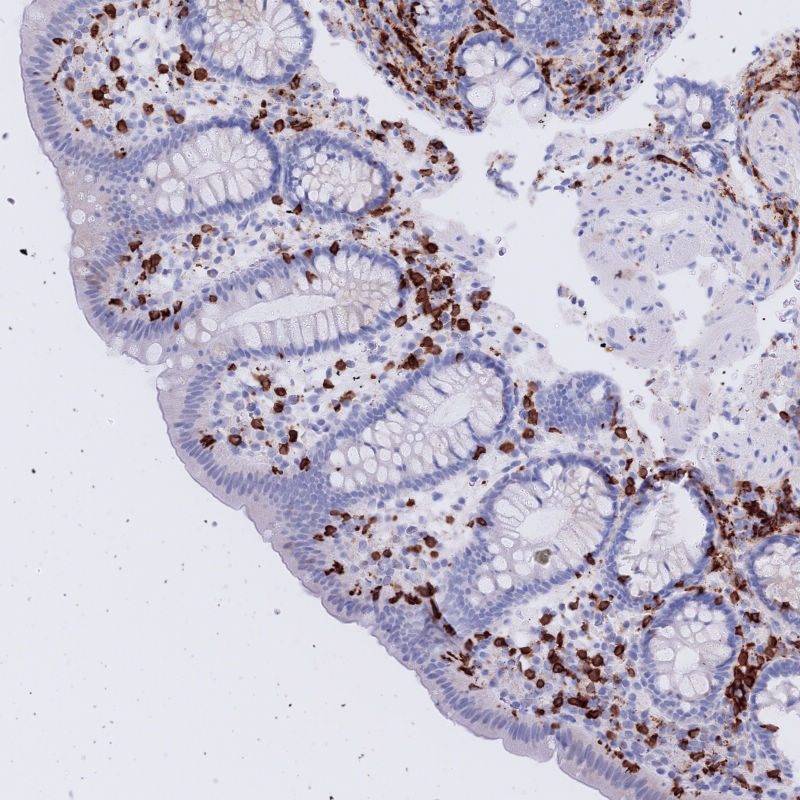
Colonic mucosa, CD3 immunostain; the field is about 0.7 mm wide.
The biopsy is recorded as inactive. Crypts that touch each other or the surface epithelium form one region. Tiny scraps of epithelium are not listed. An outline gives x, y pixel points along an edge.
Epithelium:
(32, 0) (18, 31) (23, 100) (62, 192) (74, 297) (107, 347) (119, 343) (122, 355) (145, 366) (152, 364) (150, 348) (160, 347) (156, 364) (164, 367) (155, 380) (156, 402) (189, 476) (225, 506) (241, 510) (308, 595) (340, 623) (366, 629) (414, 673) (442, 716) (475, 737) (500, 740) (506, 751) (540, 763) (555, 757) (564, 773) (608, 799) (739, 799) (678, 793) (576, 728) (521, 717) (470, 682) (458, 662) (468, 635) (487, 634) (516, 608) (581, 580) (603, 557) (601, 584) (617, 613) (660, 609) (639, 643) (639, 677) (651, 705) (678, 724) (705, 720) (732, 677) (744, 631) (735, 608) (718, 593) (699, 589) (661, 606) (704, 576) (717, 553) (718, 518) (696, 480) (674, 469) (653, 474) (622, 515) (622, 492) (608, 465) (556, 452) (492, 486) (469, 540) (429, 592) (383, 588) (349, 569) (334, 546) (345, 517) (433, 491) (477, 465) (504, 438) (516, 411) (510, 372) (480, 349) (439, 351) (336, 424) (293, 473) (230, 452) (209, 425) (211, 401) (224, 379) (254, 364) (300, 363) (373, 341) (407, 311) (412, 285) (405, 269) (362, 242) (318, 243) (207, 281) (173, 312) (151, 316) (122, 303) (113, 292) (151, 241) (244, 216) (280, 190) (294, 214) (312, 224) (375, 217) (392, 200) (394, 175) (345, 136) (302, 129) (282, 149) (246, 116) (193, 120) (137, 145) (90, 138) (69, 119) (57, 67) (87, 11) (129, 0); excluding (698, 651) (699, 652) (699, 660) (695, 664) (695, 667) (694, 668) (691, 667) (689, 669) (682, 670) (680, 676) (677, 680) (675, 677) (675, 675) (677, 673) (675, 669) (675, 661) (677, 653) (684, 647); excluding (659, 506) (660, 509) (657, 513) (658, 519) (655, 523) (655, 528) (649, 539) (649, 542) (646, 545) (647, 549) (642, 550) (639, 554) (633, 557) (634, 561) (631, 569) (636, 575) (650, 577) (653, 579) (660, 576) (662, 587) (659, 591) (654, 592) (652, 590) (651, 582) (647, 581) (638, 587) (638, 594) (635, 596) (631, 593) (633, 586) (632, 578) (629, 575) (620, 573) (619, 569) (621, 565) (618, 561) (618, 558) (620, 556) (627, 556) (630, 553) (630, 546) (633, 541) (629, 535) (635, 528) (642, 524) (639, 519) (643, 515) (646, 515) (650, 510); excluding (497, 505) (501, 500) (505, 500) (525, 517) (538, 510) (561, 509) (564, 511) (564, 520) (559, 521) (559, 528) (556, 532) (531, 540) (523, 537) (516, 530) (521, 523) (515, 516) (499, 513); excluding (668, 483) (681, 485) (688, 492) (693, 504) (706, 521) (705, 533) (696, 544) (693, 553) (684, 541) (674, 543) (667, 539) (668, 536) (673, 534) (675, 522) (671, 517) (677, 513) (673, 505) (675, 493) (666, 487); excluding (469, 391) (467, 398) (473, 407) (464, 418) (450, 423) (434, 423) (429, 420) (444, 402) (458, 393); excluding (333, 300) (332, 305) (325, 306) (322, 305) (323, 301) (321, 300) (320, 306) (317, 310) (298, 315) (294, 318) (279, 317) (266, 321) (245, 321) (241, 324) (238, 324) (235, 321) (237, 316) (260, 303) (270, 304) (280, 299) (287, 299) (291, 296) (307, 296) (309, 298) (312, 296) (320, 296) (322, 298) (329, 297)
(172, 0) (171, 20) (184, 45) (230, 84) (283, 85) (313, 51) (316, 30) (301, 0)
(411, 30) (435, 48) (447, 50) (450, 37) (463, 24) (470, 0) (401, 0)
(583, 0) (490, 0) (511, 34) (481, 31) (459, 49) (454, 65) (455, 89) (476, 129) (487, 126) (496, 97) (479, 107) (468, 95) (481, 87) (494, 93) (499, 82) (510, 89) (503, 98) (506, 106) (522, 110) (536, 99) (546, 112) (552, 110) (550, 84) (526, 49) (558, 57) (580, 49) (594, 24)
(656, 83) (656, 102) (652, 106) (652, 127) (656, 133) (675, 142) (694, 141) (696, 144) (688, 150) (685, 161) (699, 173) (707, 176) (724, 173) (730, 165) (730, 158) (713, 143) (732, 120) (727, 89) (712, 81) (700, 82) (680, 75)
(621, 392) (605, 374) (574, 373) (533, 392) (527, 401) (528, 424) (571, 436) (605, 431) (622, 410)
(777, 535) (748, 551) (746, 568) (760, 601) (799, 631) (799, 539)
(788, 658) (774, 662) (758, 676) (751, 690) (749, 720) (765, 756) (782, 770) (791, 772) (794, 770) (793, 761) (777, 746) (779, 726) (759, 718) (760, 711) (771, 706) (787, 714) (799, 710) (799, 690) (790, 680) (791, 677) (799, 676) (799, 661)
Epithelium makes up about 45% of the tissue, in 8 regions, 6 cut by the border.